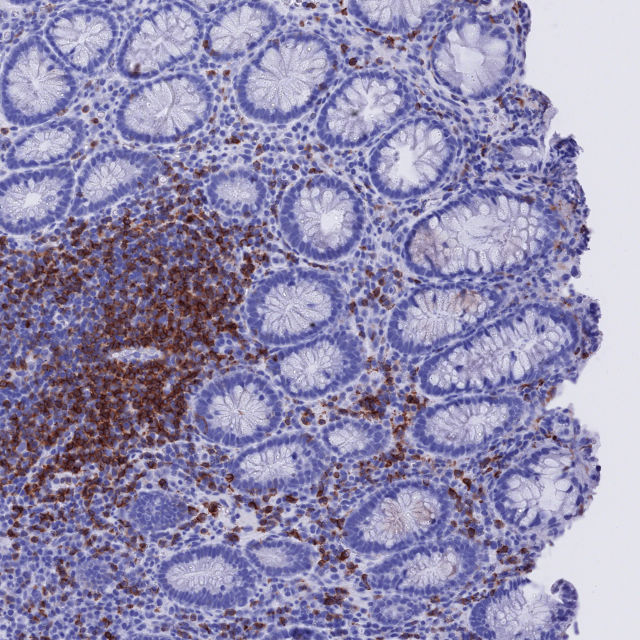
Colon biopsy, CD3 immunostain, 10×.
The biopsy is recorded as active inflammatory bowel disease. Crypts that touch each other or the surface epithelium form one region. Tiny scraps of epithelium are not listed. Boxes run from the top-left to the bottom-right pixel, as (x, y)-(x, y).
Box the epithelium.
(0, 0)-(158, 235)
(115, 0)-(338, 144)
(316, 70)-(457, 200)
(348, 0)-(455, 35)
(428, 8)-(517, 102)
(206, 168)-(267, 218)
(280, 175)-(365, 261)
(387, 187)-(580, 458)
(492, 136)-(548, 178)
(194, 372)-(387, 495)
(246, 269)-(363, 399)
(128, 491)-(188, 530)
(343, 478)-(478, 623)
(494, 446)-(586, 533)
(75, 559)-(114, 589)
(157, 538)-(313, 610)
(263, 628)-(327, 639)
(469, 577)-(579, 639)
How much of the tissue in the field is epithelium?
About 45%.